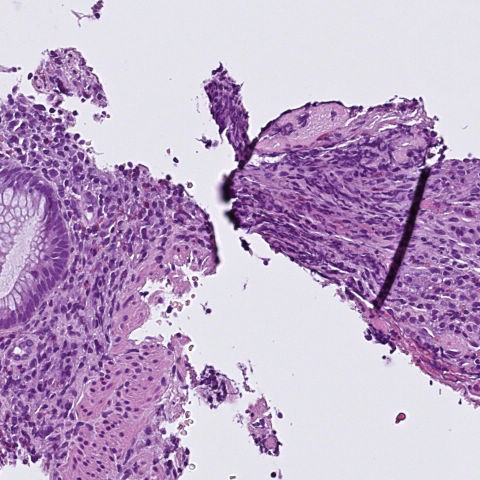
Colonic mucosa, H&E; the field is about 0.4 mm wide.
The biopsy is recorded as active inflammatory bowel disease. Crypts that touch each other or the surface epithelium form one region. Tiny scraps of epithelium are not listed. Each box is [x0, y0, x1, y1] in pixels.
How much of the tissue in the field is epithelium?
About 5%.
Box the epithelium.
[0, 158, 72, 331]